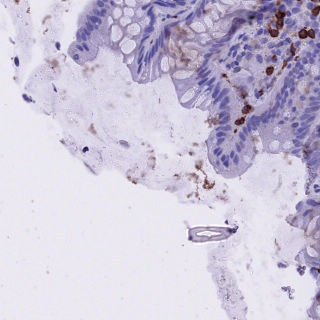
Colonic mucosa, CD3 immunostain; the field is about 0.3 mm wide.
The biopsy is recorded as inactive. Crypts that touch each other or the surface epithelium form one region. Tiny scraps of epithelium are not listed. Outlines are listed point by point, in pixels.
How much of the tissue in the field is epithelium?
About 45%.
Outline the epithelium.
(87, 1) (71, 59) (83, 66) (110, 52) (137, 81) (167, 79) (182, 107) (207, 114) (206, 153) (218, 174) (236, 177) (264, 154) (295, 157) (319, 174) (319, 37) (238, 128) (238, 98) (217, 64) (234, 36) (267, 19) (275, 0) (203, 0) (160, 31) (165, 14) (192, 0)
(307, 194) (295, 205) (295, 213) (285, 220) (290, 226) (299, 228) (306, 240) (295, 256) (296, 265) (305, 265) (314, 272) (319, 270) (319, 196)